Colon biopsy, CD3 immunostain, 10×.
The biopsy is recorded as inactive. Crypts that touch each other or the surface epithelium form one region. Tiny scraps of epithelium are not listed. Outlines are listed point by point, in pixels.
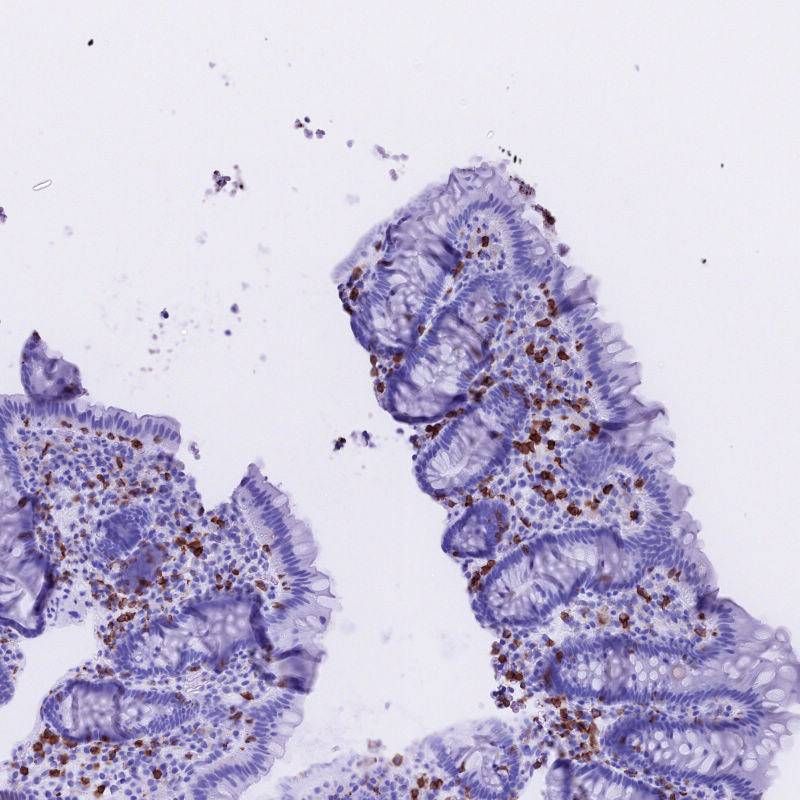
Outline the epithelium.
(460, 168) (416, 198) (388, 227) (372, 283) (350, 313) (351, 332) (360, 345) (398, 363) (387, 376) (383, 399) (395, 421) (431, 423) (458, 411) (418, 461) (417, 482) (439, 501) (486, 483) (511, 455) (530, 414) (525, 390) (512, 382) (469, 397) (473, 379) (491, 362) (497, 330) (510, 312) (507, 274) (471, 280) (420, 339) (446, 287) (459, 275) (461, 234) (471, 221) (492, 221) (503, 235) (512, 276) (552, 297) (603, 411) (594, 441) (576, 452) (571, 466) (587, 481) (626, 473) (645, 500) (643, 527) (631, 534) (605, 526) (548, 533) (509, 554) (478, 586) (477, 609) (495, 630) (530, 628) (583, 593) (627, 591) (663, 572) (689, 595) (694, 613) (711, 625) (708, 643) (640, 642) (624, 635) (566, 638) (541, 665) (542, 685) (566, 699) (686, 708) (721, 700) (738, 706) (741, 713) (731, 720) (627, 718) (603, 738) (611, 754) (645, 772) (710, 788) (724, 784) (733, 799) (764, 799) (783, 736) (792, 735) (794, 716) (788, 708) (799, 704) (799, 660) (782, 629) (719, 595) (698, 525) (686, 510) (691, 491) (669, 472) (676, 461) (674, 445) (657, 427) (666, 414) (633, 392) (641, 384) (640, 365) (622, 358) (631, 347) (596, 315) (597, 286) (591, 276) (573, 279) (575, 268) (523, 216) (527, 195) (501, 167) (482, 163)
(37, 334) (21, 355) (23, 392) (0, 394) (0, 624) (27, 638) (45, 629) (55, 576) (36, 541) (40, 503) (24, 484) (12, 448) (14, 430) (38, 424) (86, 427) (172, 451) (182, 443) (181, 425) (171, 417) (87, 400) (78, 370) (52, 356)
(134, 507) (117, 513) (99, 524) (100, 538) (97, 542) (97, 550) (109, 567) (111, 576) (118, 586) (127, 591) (144, 591) (154, 579) (157, 567) (155, 558) (148, 550) (141, 550) (131, 559) (126, 559) (125, 556) (141, 539) (142, 532) (150, 527) (153, 521) (151, 514) (146, 509)
(253, 463) (237, 492) (281, 580) (279, 599) (266, 609) (247, 585) (243, 594) (195, 601) (131, 634) (113, 655) (119, 670) (141, 679) (223, 668) (250, 649) (276, 668) (275, 690) (245, 714) (244, 745) (203, 773) (189, 799) (239, 799) (270, 774) (303, 719) (322, 658) (318, 639) (333, 611) (331, 579) (315, 565) (319, 548) (311, 528)
(506, 506) (497, 501) (482, 501) (469, 507) (446, 530) (442, 540) (444, 550) (457, 559) (491, 557) (511, 526)
(0, 658) (0, 707) (6, 705) (15, 693) (13, 677)
(40, 709) (44, 722) (77, 744) (143, 739) (195, 719) (219, 719) (223, 711) (214, 695) (187, 697) (176, 691) (130, 689) (118, 681) (77, 678) (52, 694)
(429, 739) (441, 768) (470, 798) (516, 799) (523, 788) (522, 756) (514, 736) (499, 720) (483, 722) (469, 743) (443, 733)
(545, 778) (546, 799) (665, 799) (657, 789) (606, 767) (561, 757)
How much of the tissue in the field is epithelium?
About 55%.